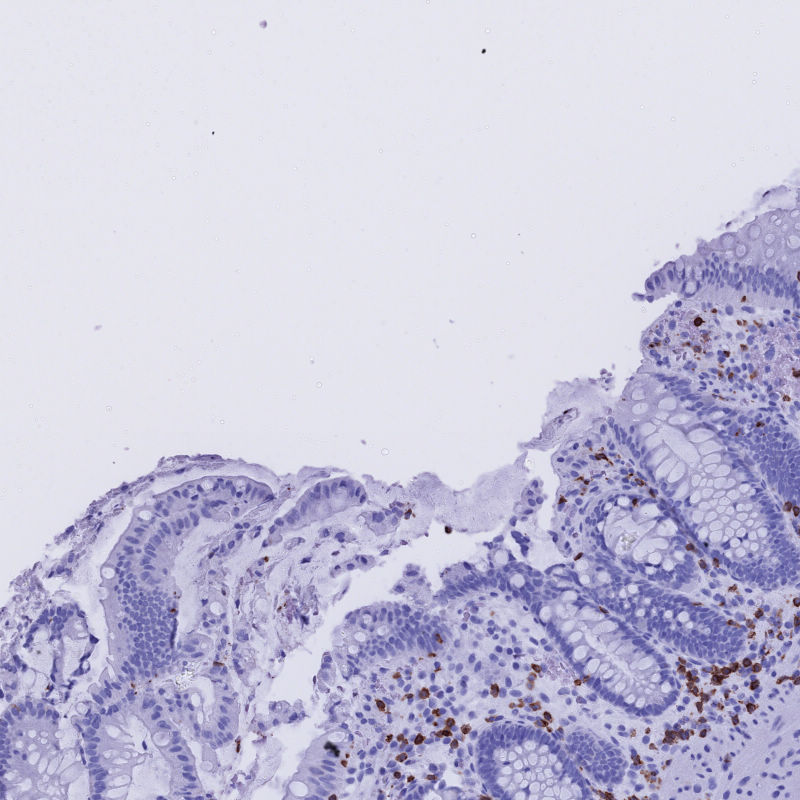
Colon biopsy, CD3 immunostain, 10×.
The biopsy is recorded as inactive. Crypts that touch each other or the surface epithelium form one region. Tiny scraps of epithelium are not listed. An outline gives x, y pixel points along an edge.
Epithelium makes up about 55% of the tissue, in 11 regions, 6 cut by the border.
Epithelium:
(799, 184) (790, 203) (772, 206) (655, 270) (634, 298) (651, 304) (674, 294) (702, 306) (753, 305) (799, 314)
(798, 434) (645, 362) (602, 415) (614, 444) (660, 494) (605, 494) (583, 526) (594, 552) (541, 568) (531, 559) (545, 492) (534, 476) (511, 504) (507, 529) (472, 560) (447, 567) (438, 590) (410, 567) (395, 585) (399, 600) (348, 612) (313, 679) (315, 698) (324, 696) (320, 733) (281, 799) (340, 799) (356, 744) (343, 688) (380, 665) (442, 657) (454, 635) (450, 613) (487, 593) (521, 603) (603, 701) (638, 719) (664, 715) (680, 684) (643, 632) (706, 662) (732, 661) (747, 649) (741, 625) (685, 594) (699, 575) (698, 551) (766, 593) (799, 583) (799, 547) (771, 494) (799, 521)
(365, 486) (351, 476) (321, 481) (284, 512) (282, 493) (226, 473) (172, 484) (135, 507) (98, 567) (106, 656) (97, 678) (88, 679) (99, 640) (76, 601) (47, 606) (25, 635) (46, 682) (43, 694) (20, 696) (0, 715) (0, 799) (128, 799) (142, 767) (167, 791) (153, 799) (215, 799) (200, 774) (221, 770) (220, 752) (240, 741) (242, 714) (231, 673) (208, 658) (229, 607) (230, 563) (251, 543) (264, 553) (368, 500); excluding (178, 674) (183, 675) (185, 671) (191, 671) (193, 678) (198, 675) (207, 677) (212, 684) (214, 701) (210, 705) (205, 705) (205, 697) (199, 690) (194, 687) (184, 689) (178, 683); excluding (193, 559) (195, 561) (195, 575) (192, 580) (192, 585) (194, 588) (193, 598) (196, 609) (192, 619) (182, 629) (180, 627) (179, 617) (183, 591) (178, 583) (175, 571) (177, 562) (180, 559)
(400, 500) (381, 505) (376, 510) (360, 516) (360, 519) (376, 538) (385, 538) (399, 526) (404, 509)
(235, 622) (231, 635) (230, 659) (241, 683) (248, 687) (254, 673) (252, 632) (248, 624)
(318, 531) (319, 537) (328, 541) (338, 541) (344, 546) (354, 543) (358, 537) (357, 532) (354, 529) (349, 529) (342, 525) (326, 526)
(377, 559) (372, 553) (365, 552) (360, 556) (352, 556) (335, 562) (330, 567) (329, 572) (333, 577) (338, 578) (355, 570) (365, 571) (373, 568) (377, 563)
(13, 641) (0, 644) (0, 697) (7, 699) (16, 694) (21, 686) (21, 677) (27, 668) (26, 663) (19, 656) (17, 644)
(310, 714) (301, 700) (272, 701) (268, 705) (269, 712) (266, 715) (257, 714) (249, 727) (254, 733) (268, 732) (282, 724) (297, 727) (309, 719)
(475, 747) (477, 774) (494, 799) (596, 799) (589, 781) (619, 786) (628, 766) (620, 746) (586, 728) (558, 740) (532, 726) (496, 724)
(404, 799) (483, 799) (444, 780) (421, 783)